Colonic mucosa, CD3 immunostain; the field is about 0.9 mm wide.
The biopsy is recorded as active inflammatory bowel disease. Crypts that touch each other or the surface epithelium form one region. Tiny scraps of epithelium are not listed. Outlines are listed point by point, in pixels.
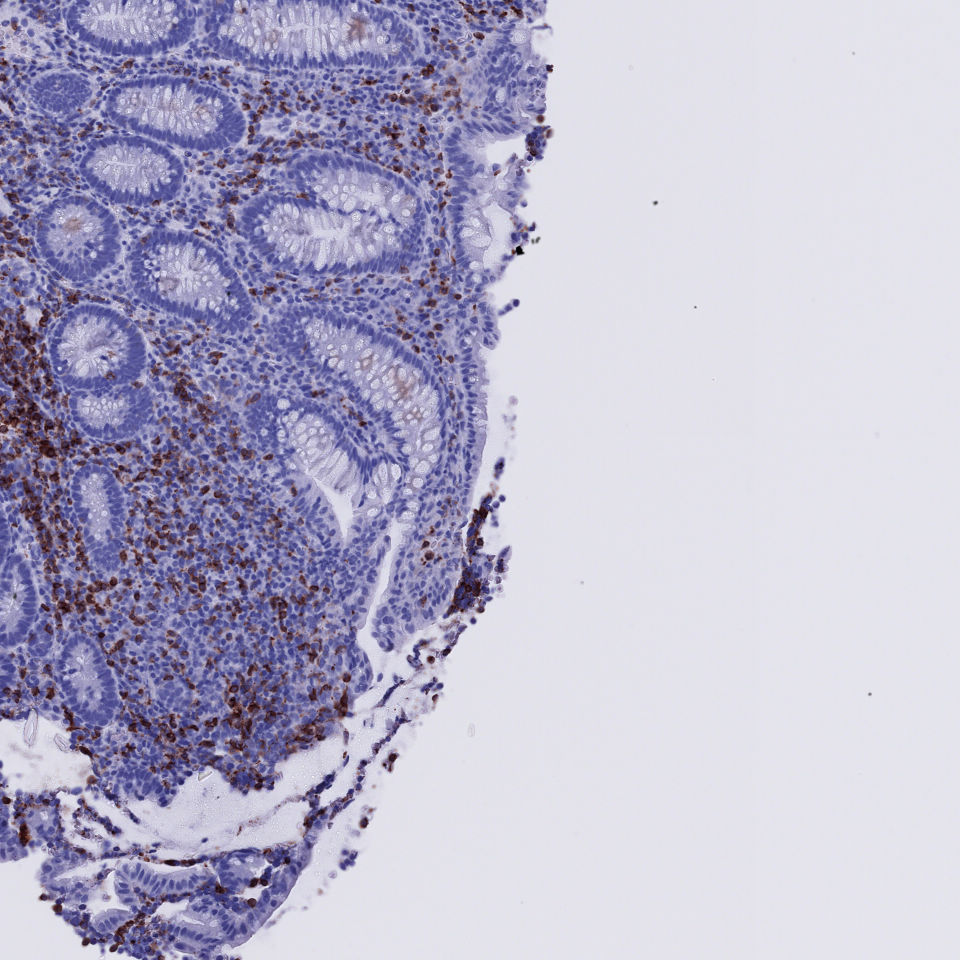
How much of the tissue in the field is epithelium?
About 40%.
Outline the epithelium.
32,88 33,100 50,113 72,113 81,108 89,98 91,89 88,82 73,73 44,76
66,17 81,41 129,56 178,48 201,20 223,58 291,71 390,69 418,47 407,23 361,0 209,0 198,12 182,0 76,0
107,99 107,114 121,127 182,149 221,150 235,145 245,134 245,118 230,98 189,78 129,80 114,88
525,16 511,19 470,67 468,79 480,112 458,123 444,142 450,172 447,199 453,250 475,306 471,321 456,340 466,412 464,492 468,497 474,494 489,436 491,380 485,355 500,340 498,310 489,289 503,279 510,263 506,254 492,265 486,262 495,240 494,226 486,212 496,206 516,222 528,186 520,158 512,156 503,164 490,163 485,149 530,128 536,119 535,97 546,86 547,72 533,45 535,28
59,198 50,202 37,218 40,253 53,269 71,281 94,278 111,267 120,252 117,219 91,198 82,195
86,146 80,163 81,173 94,189 113,202 153,206 178,194 184,176 183,166 168,149 157,143 112,135
135,244 129,276 143,301 229,334 254,320 255,307 237,272 202,239 155,230
242,214 243,233 271,266 306,276 406,273 427,227 423,200 404,179 333,153 286,173 296,196 268,193
76,307 49,341 52,364 73,390 71,415 89,436 130,437 154,410 154,398 142,380 147,360 143,337 110,307
293,307 273,327 280,347 343,389 381,427 392,452 363,455 325,406 279,391 250,393 246,424 277,460 288,505 324,553 340,561 367,558 350,614 391,653 438,619 459,580 443,572 411,594 400,580 435,480 449,461 449,399 427,364 396,338 327,307
0,503 0,643 6,647 26,643 29,655 41,658 54,644 55,626 47,616 37,618 32,572 20,555 10,551 11,534
88,461 72,480 73,505 92,562 115,572 127,555 127,505 113,472
77,634 58,657 58,680 72,709 87,723 104,726 116,712 116,682 100,647 87,635
0,650 0,722 5,719 5,705 11,697 16,683 16,667 11,658 6,653
117,774 116,778 124,789 138,798 151,801 161,808 169,807 174,800 175,795 171,785 160,780 149,770 127,767
0,808 0,863 24,859 30,851 18,841 7,813
16,813 16,819 24,822 40,839 59,844 63,839 60,814 51,800 43,799
82,845 54,853 42,867 39,881 58,907 74,909 87,905 96,893 95,882 86,875 77,874 89,856
267,858 257,847 241,847 214,856 210,867 157,871 142,862 125,863 112,872 113,891 121,907 93,915 90,924 97,934 106,936 132,921 140,911 133,892 136,886 158,897 189,894 218,880 230,892 254,889
334,808 329,806 299,840 295,859 278,867 269,885 256,898 242,903 235,913 205,900 190,902 167,918 165,926 177,937 172,950 195,959 214,959 224,948 236,947 255,934 286,899 312,861 330,825